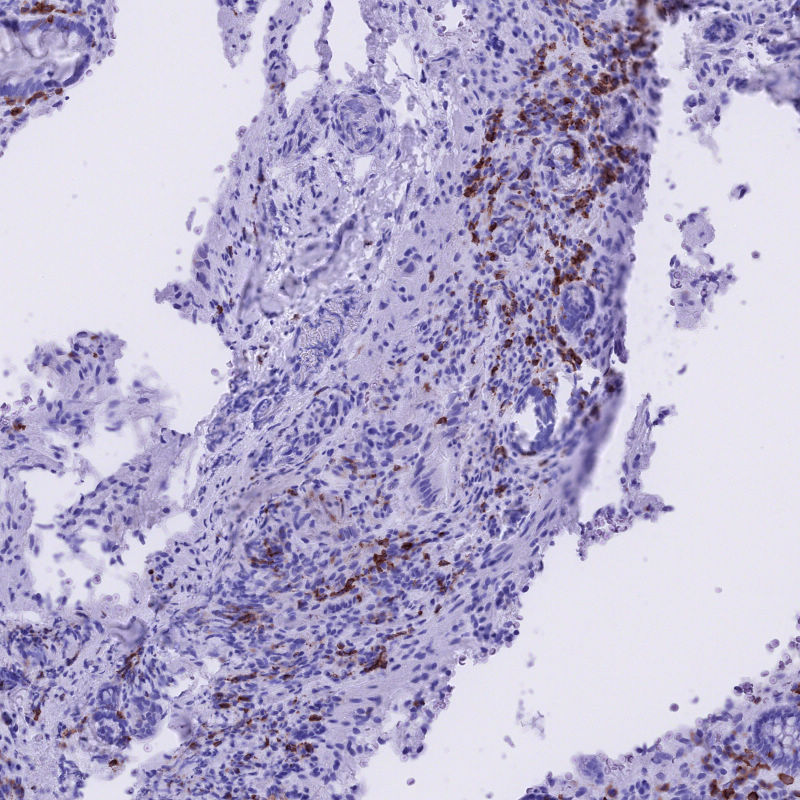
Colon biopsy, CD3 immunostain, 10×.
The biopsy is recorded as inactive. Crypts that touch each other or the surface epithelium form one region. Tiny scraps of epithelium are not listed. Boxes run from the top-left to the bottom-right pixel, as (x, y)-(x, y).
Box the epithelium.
(0, 18)-(94, 103)
(767, 35)-(799, 55)
(546, 139)-(583, 189)
(561, 287)-(593, 332)
(404, 431)-(455, 511)
(508, 402)-(555, 455)
(751, 706)-(799, 778)
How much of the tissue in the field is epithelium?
Under 5%.